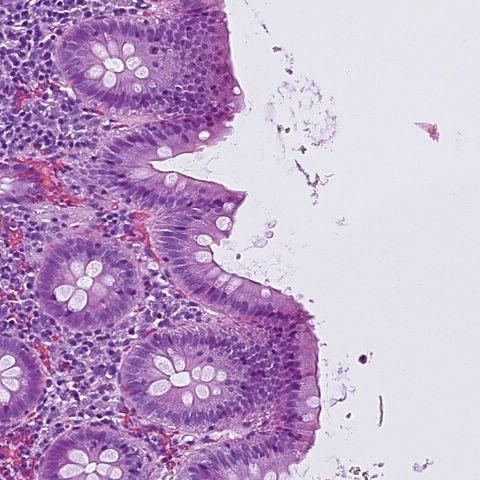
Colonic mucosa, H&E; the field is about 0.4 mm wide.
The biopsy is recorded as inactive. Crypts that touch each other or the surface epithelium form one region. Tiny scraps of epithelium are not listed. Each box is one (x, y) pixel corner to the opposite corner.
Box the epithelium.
(57, 0) to (322, 479)
(0, 161) to (48, 209)
(37, 232) to (139, 330)
(0, 336) to (44, 424)
(40, 428) to (150, 479)
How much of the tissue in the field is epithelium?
About 60%.